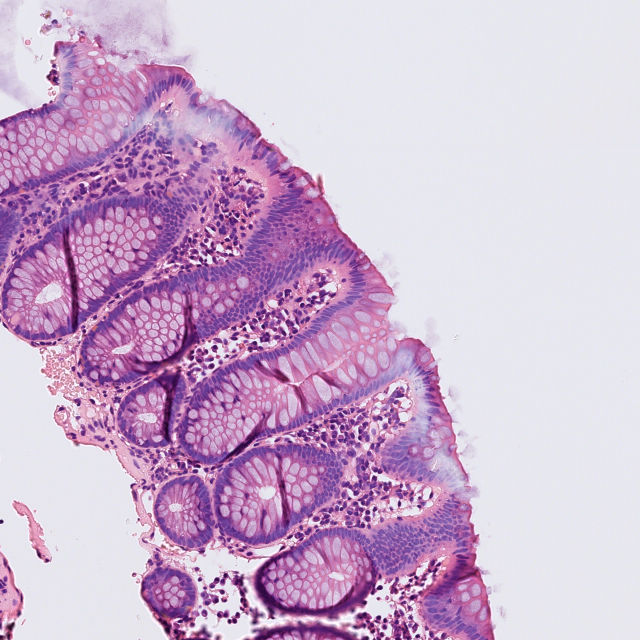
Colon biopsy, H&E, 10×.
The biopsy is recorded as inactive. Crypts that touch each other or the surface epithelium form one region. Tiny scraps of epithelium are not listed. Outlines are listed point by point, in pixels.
Epithelium:
58,42 58,95 0,120 0,199 99,166 167,101 183,125 211,135 267,187 267,202 237,255 136,291 88,333 79,364 90,382 106,389 134,383 179,362 316,270 339,276 334,300 302,330 217,369 184,408 189,389 179,374 161,375 121,402 117,427 130,443 161,449 171,444 175,430 177,443 194,461 230,462 212,492 195,475 166,483 153,506 159,529 189,551 204,548 217,530 251,547 279,541 338,497 344,459 290,441 247,447 359,404 398,381 412,382 411,415 381,451 380,464 394,479 438,488 433,504 368,531 320,529 265,562 254,587 275,612 332,619 363,605 380,579 439,557 440,577 416,602 422,621 452,639 495,639 489,595 479,591 469,477 435,359 423,342 390,335 391,288 340,228 311,176 184,70 141,64 124,72 98,40
9,207 0,207 0,279 10,253 12,241 21,225 18,213
205,176 188,171 157,189 89,202 67,214 9,270 0,296 7,327 31,343 75,333 151,271 195,221 208,197
157,568 145,577 141,585 141,595 154,614 165,619 187,615 198,600 193,580 185,572 171,566
357,639 347,631 320,623 276,626 261,631 254,639
Epithelium makes up about 65% of the tissue, in 5 regions, 4 cut by the border.